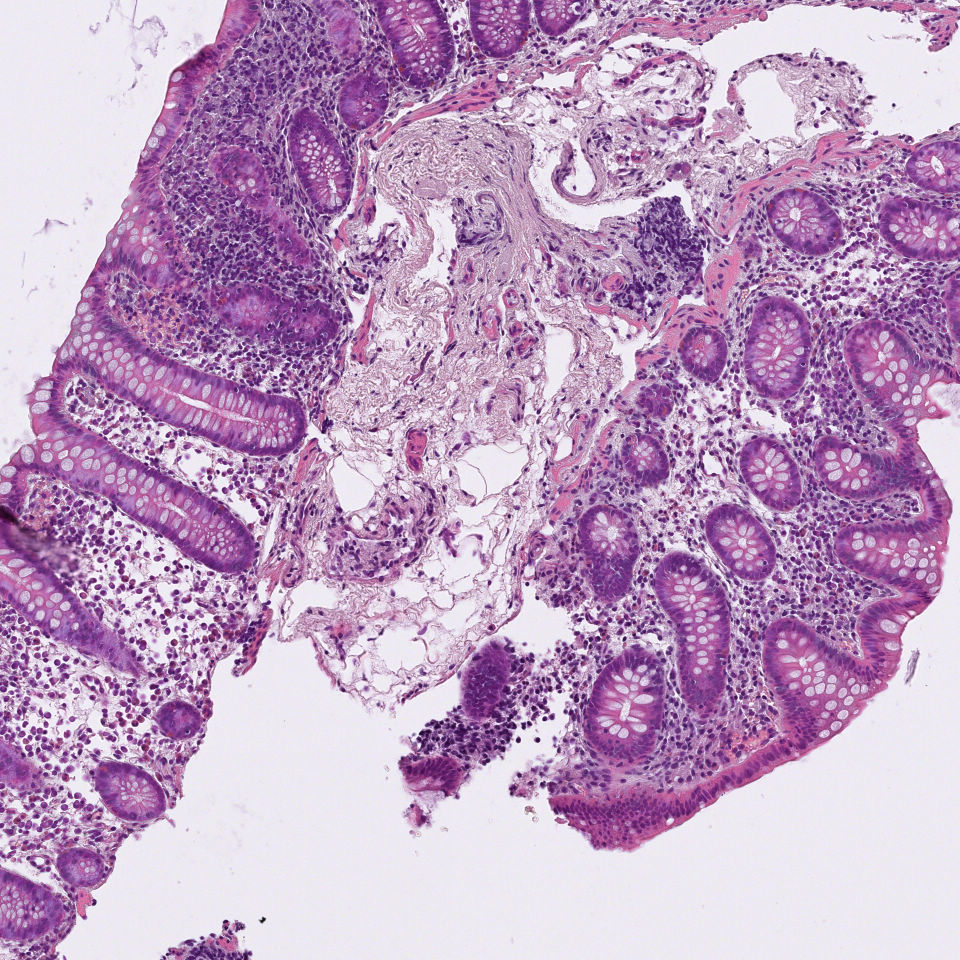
Colon biopsy, H&E, 10×.
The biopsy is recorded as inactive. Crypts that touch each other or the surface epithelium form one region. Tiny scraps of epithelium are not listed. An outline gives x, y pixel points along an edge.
Epithelium makes up about 30% of the tissue, in 28 regions, 9 cut by the border.
Epithelium:
260,0 227,0 215,40 171,74 122,215 80,292 69,334 55,353 50,373 28,395 34,440 0,471 0,596 44,634 124,674 143,670 140,655 90,613 21,540 16,521 29,478 46,476 106,497 129,518 213,570 238,574 254,560 255,542 239,519 214,499 77,424 67,412 66,387 75,377 93,379 157,421 239,454 278,457 302,443 308,424 298,402 197,370 158,352 131,329 110,299 110,284 117,273 134,275 162,290 185,279 187,269 161,189 162,161 207,79 255,28 262,12
302,109 294,116 289,130 290,158 313,208 333,217 341,214 350,203 354,170 336,137 319,116
303,0 321,18 332,47 344,57 355,57 361,50 362,38 358,23 341,0
372,74 355,76 342,87 339,97 340,115 347,125 357,130 365,130 374,125 389,104 389,92 385,83
370,0 407,85 422,91 437,86 451,73 456,47 437,0
469,22 480,49 502,60 525,45 532,12 544,33 556,37 576,25 586,0 469,0
216,157 213,169 230,203 266,233 272,234 281,251 299,264 308,263 310,251 292,222 272,203 270,184 259,160 240,150
770,200 766,208 768,223 775,236 789,248 806,255 820,256 840,244 843,228 840,218 817,193 790,187
884,204 880,232 901,255 930,262 959,257 959,212 907,196 895,196
941,139 916,149 906,166 906,172 922,189 946,196 959,192 959,143
218,304 221,320 243,337 319,348 340,328 338,315 327,305 288,298 258,285 238,287
959,277 950,282 945,295 957,343 955,364 920,353 900,330 879,320 861,323 847,338 845,353 854,381 892,436 893,447 871,450 830,436 812,456 823,482 840,496 869,500 913,492 921,501 920,513 909,521 851,524 835,539 836,552 846,566 901,593 872,604 861,616 862,657 841,650 796,619 775,622 765,636 763,663 781,711 780,736 743,762 686,789 659,792 648,786 624,786 599,796 552,799 553,812 596,849 630,851 683,824 726,793 827,743 887,688 899,667 901,637 908,622 933,602 944,577 953,503 919,444 917,425 946,415 929,393 932,386 959,385
698,326 686,333 678,352 689,374 712,383 718,380 725,367 728,347 720,332 711,326
773,296 755,310 743,368 754,389 780,401 802,386 814,342 803,311 787,298
598,505 579,522 579,548 585,557 586,578 594,595 605,603 613,603 632,589 641,539 634,520 613,505
636,432 628,435 622,443 622,463 637,483 652,488 669,475 669,459 657,437 651,433
653,385 639,395 637,404 654,418 662,419 672,411 674,399 666,387
718,507 706,521 706,537 713,550 740,578 752,582 766,578 777,562 777,551 766,528 740,506
751,440 739,457 746,484 768,508 788,511 797,505 802,491 795,461 787,448 771,437
676,552 661,562 654,587 675,627 684,698 691,709 706,716 718,704 727,679 731,607 714,573 695,557
0,738 0,780 16,787 25,787 36,776 36,771 18,749
99,767 94,783 101,799 115,816 125,821 144,823 158,818 165,811 165,793 150,774 125,762 110,761
174,700 159,711 157,722 163,733 182,741 194,736 199,731 201,716 187,702
402,768 404,781 418,796 450,797 456,793 462,779 460,766 447,757 407,763
497,640 487,643 472,659 461,684 462,706 477,720 495,712 509,676 509,650
640,646 622,652 607,665 584,712 587,740 616,763 633,764 647,757 664,718 665,674 659,660
0,867 1,941 36,939 61,923 64,909 50,890
62,852 57,860 57,869 64,881 78,889 89,891 104,881 107,871 102,857 89,848 70,848